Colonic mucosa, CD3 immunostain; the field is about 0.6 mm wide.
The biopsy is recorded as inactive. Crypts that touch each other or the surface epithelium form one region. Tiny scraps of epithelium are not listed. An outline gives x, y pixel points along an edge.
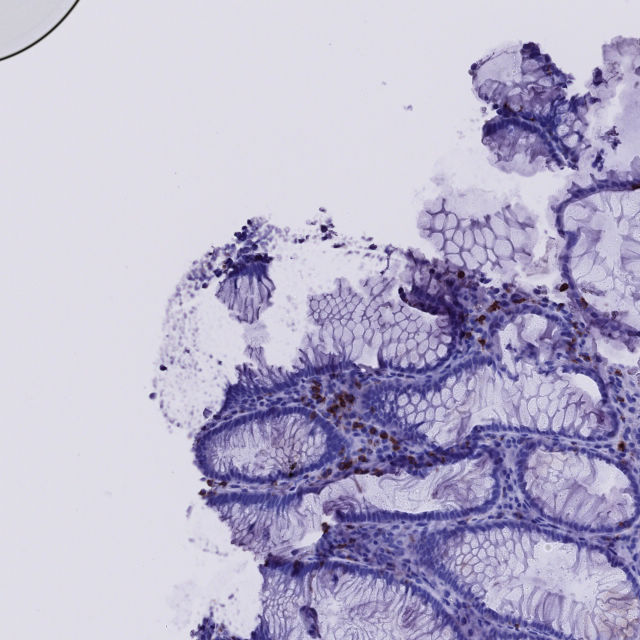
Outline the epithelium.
(472, 68) (477, 96) (499, 114) (484, 127) (483, 142) (501, 170) (532, 177) (565, 164) (580, 171) (588, 163) (591, 99) (571, 95) (569, 77) (538, 47) (526, 43) (507, 64) (491, 59)
(536, 217) (526, 208) (508, 207) (482, 220) (466, 218) (443, 202) (426, 209) (420, 227) (439, 257) (411, 253) (382, 279) (358, 289) (341, 283) (332, 291) (314, 293) (308, 301) (311, 330) (292, 364) (270, 364) (262, 348) (249, 346) (223, 391) (222, 404) (231, 409) (300, 380) (341, 371) (437, 372) (458, 346) (457, 305) (463, 283) (520, 266) (532, 268)
(639, 156) (552, 203) (571, 298) (592, 327) (630, 347) (639, 342)
(566, 321) (526, 302) (490, 324) (491, 355) (436, 378) (382, 381) (364, 390) (364, 417) (429, 448) (427, 456) (360, 463) (293, 493) (205, 497) (236, 546) (272, 553) (259, 568) (261, 611) (253, 639) (469, 639) (435, 597) (404, 578) (272, 552) (294, 551) (331, 524) (441, 522) (486, 513) (501, 493) (503, 460) (481, 442) (484, 435) (586, 442) (617, 435) (619, 417) (607, 385) (578, 362) (577, 339)
(261, 264) (241, 265) (218, 288) (219, 299) (246, 322) (266, 309) (274, 291) (269, 271)
(348, 444) (312, 410) (271, 407) (207, 430) (196, 440) (195, 457) (213, 480) (266, 484) (318, 471) (342, 456)
(523, 444) (517, 484) (542, 518) (587, 534) (613, 534) (636, 522) (639, 485) (626, 462) (560, 441)
(418, 537) (417, 562) (480, 614) (546, 634) (494, 629) (482, 639) (639, 639) (638, 580) (601, 545) (512, 520); excluding (538, 548) (542, 545) (557, 545) (566, 554) (562, 561) (567, 571) (575, 576) (585, 574) (589, 580) (596, 580) (594, 597) (588, 601) (577, 600) (571, 594) (552, 589) (538, 570) (531, 573) (531, 566) (537, 560)
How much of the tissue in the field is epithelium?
About 70%.